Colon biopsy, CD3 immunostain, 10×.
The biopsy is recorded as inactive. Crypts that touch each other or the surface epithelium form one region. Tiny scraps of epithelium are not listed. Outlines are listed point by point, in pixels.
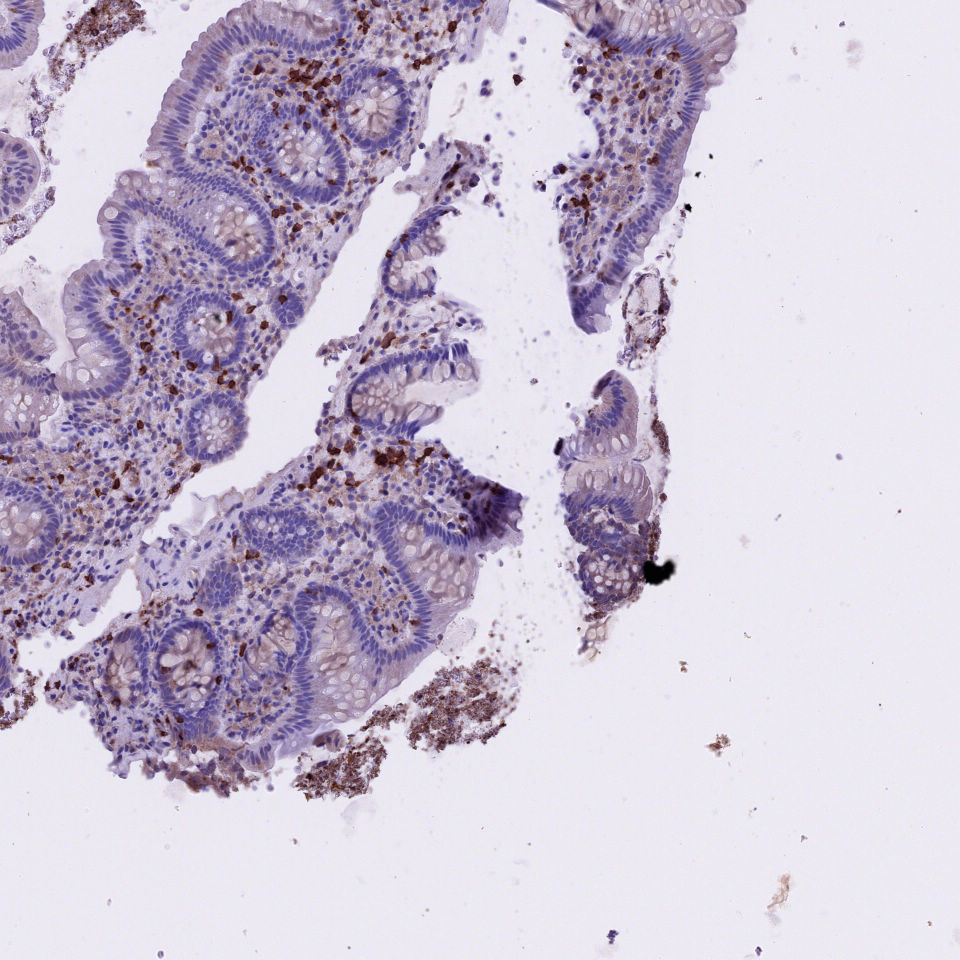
Epithelium:
(346, 0) (254, 0) (228, 12) (191, 46) (147, 139) (149, 170) (119, 175) (97, 216) (102, 257) (86, 263) (64, 287) (61, 307) (71, 355) (57, 371) (24, 364) (48, 361) (58, 345) (24, 301) (22, 289) (0, 288) (0, 446) (38, 438) (60, 404) (105, 402) (129, 390) (133, 357) (104, 308) (141, 272) (135, 239) (142, 223) (167, 229) (232, 274) (259, 271) (275, 256) (276, 228) (262, 202) (237, 180) (196, 165) (188, 140) (208, 97) (228, 81) (238, 54) (270, 45) (314, 56) (340, 46) (352, 24)
(44, 0) (2, 0) (7, 23) (0, 29) (0, 71) (22, 67) (37, 49) (39, 27) (45, 17)
(266, 109) (251, 131) (251, 149) (271, 182) (307, 204) (339, 197) (348, 179) (348, 154) (335, 131) (298, 103)
(370, 64) (344, 80) (335, 110) (345, 134) (358, 147) (377, 152) (394, 145) (406, 131) (410, 96) (394, 69)
(750, 0) (619, 0) (621, 7) (615, 0) (540, 0) (600, 46) (631, 58) (662, 56) (682, 73) (678, 99) (649, 163) (643, 204) (613, 233) (596, 277) (571, 292) (572, 316) (587, 334) (604, 328) (606, 307) (643, 263) (646, 248) (677, 200) (692, 138) (708, 105) (706, 95) (722, 81) (722, 69) (736, 49) (736, 21)
(0, 129) (0, 223) (29, 200) (40, 178) (40, 160) (32, 145)
(452, 209) (438, 207) (428, 210) (416, 218) (388, 250) (381, 264) (381, 287) (386, 295) (407, 303) (421, 301) (436, 293) (439, 279) (436, 269) (431, 265) (421, 269) (419, 262) (425, 257) (437, 257) (445, 250) (446, 239) (440, 230) (442, 219) (452, 215)
(196, 292) (178, 307) (171, 340) (190, 368) (217, 372) (242, 355) (250, 323) (244, 310) (215, 292)
(274, 290) (269, 298) (269, 306) (273, 315) (285, 328) (297, 327) (302, 323) (306, 314) (306, 304) (301, 296) (289, 286)
(467, 344) (455, 342) (391, 355) (368, 368) (345, 395) (347, 414) (357, 424) (399, 441) (413, 439) (424, 427) (436, 422) (442, 410) (436, 404) (410, 398) (409, 389) (417, 384) (461, 382) (474, 377) (477, 368)
(615, 369) (595, 386) (598, 402) (583, 423) (557, 445) (561, 460) (573, 465) (561, 501) (582, 548) (579, 578) (601, 611) (630, 602) (655, 578) (653, 555) (638, 529) (659, 505) (659, 495) (635, 459) (639, 398)
(0, 474) (0, 566) (33, 566) (59, 541) (59, 512) (37, 490)
(519, 496) (496, 486) (459, 533) (403, 502) (379, 505) (372, 529) (411, 600) (408, 631) (399, 643) (386, 646) (338, 586) (316, 583) (299, 592) (291, 608) (265, 620) (242, 655) (248, 682) (281, 685) (289, 695) (284, 716) (253, 744) (233, 743) (219, 733) (226, 674) (219, 637) (196, 619) (169, 629) (154, 666) (174, 736) (191, 750) (213, 754) (231, 776) (262, 772) (310, 748) (338, 753) (336, 726) (362, 717) (440, 646) (448, 625) (472, 599) (480, 556) (518, 541)
(223, 393) (208, 393) (188, 412) (185, 447) (191, 459) (201, 464) (224, 462) (236, 454) (247, 437) (248, 419) (237, 400)
(241, 519) (247, 541) (261, 554) (281, 563) (298, 564) (310, 558) (324, 539) (324, 528) (319, 520) (298, 509) (259, 506)
(0, 633) (0, 714) (10, 693) (14, 677) (9, 652)
(138, 627) (126, 627) (109, 639) (100, 675) (107, 697) (125, 709) (139, 703) (149, 688) (149, 640)
(233, 561) (223, 561) (207, 571) (194, 588) (194, 595) (190, 600) (192, 604) (201, 607) (206, 613) (235, 611) (242, 592) (242, 579)
Epithelium makes up about 40% of the tissue, in 18 regions, 6 cut by the border.